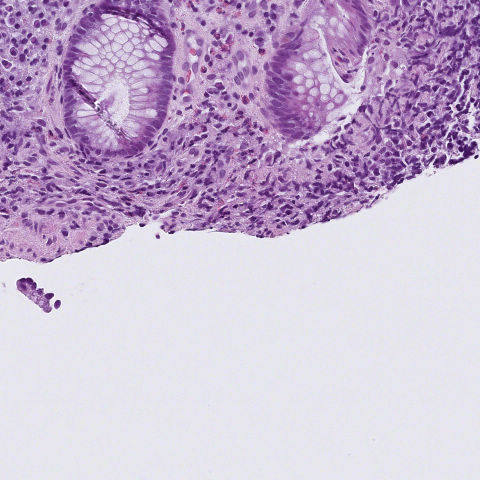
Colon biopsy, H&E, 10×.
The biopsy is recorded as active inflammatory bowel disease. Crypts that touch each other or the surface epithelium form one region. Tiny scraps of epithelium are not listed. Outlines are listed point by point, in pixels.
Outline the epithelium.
164,0 101,0 73,27 61,68 62,120 89,158 135,156 166,120 178,46; excluding 117,77 123,79 128,87 129,112 120,125 113,121 113,114 110,111 116,102 116,94 113,92 107,98 100,99 107,84
364,0 311,0 282,32 265,66 263,106 288,142 317,135 358,96 373,30
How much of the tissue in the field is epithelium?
About 25%.